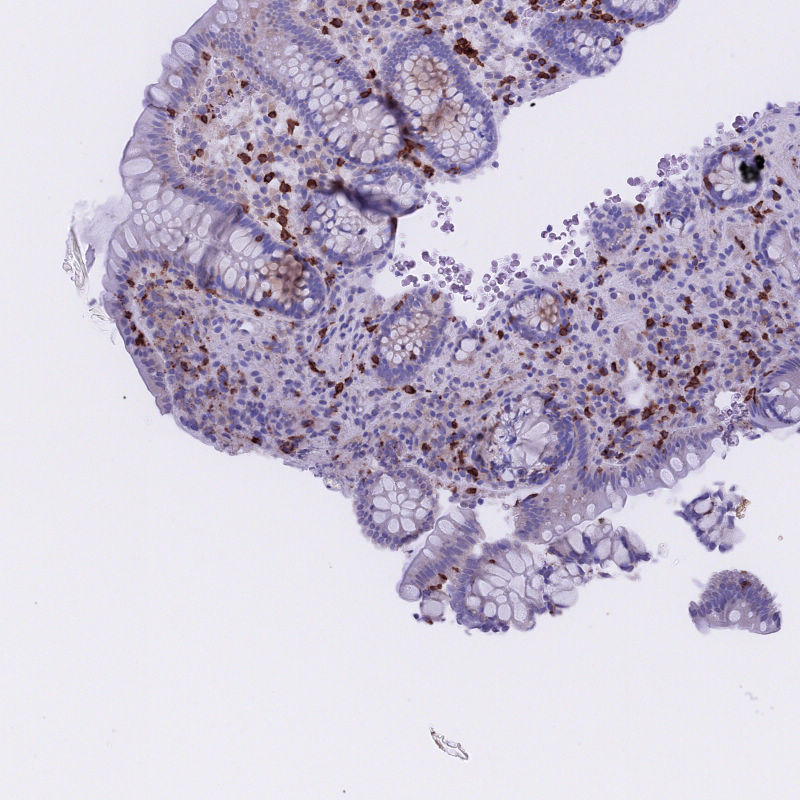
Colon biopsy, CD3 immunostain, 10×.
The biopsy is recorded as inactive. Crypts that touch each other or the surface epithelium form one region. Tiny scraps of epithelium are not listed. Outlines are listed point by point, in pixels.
Epithelium makes up about 45% of the tissue, in 13 regions, 4 cut by the border.
Epithelium:
(438, 32) (413, 30) (392, 45) (380, 64) (380, 92) (311, 25) (304, 0) (216, 0) (172, 42) (160, 77) (143, 92) (118, 172) (129, 212) (108, 240) (99, 297) (162, 415) (173, 410) (166, 370) (133, 307) (137, 279) (147, 267) (295, 321) (315, 318) (327, 299) (307, 256) (239, 204) (192, 182) (181, 164) (176, 125) (213, 62) (233, 62) (325, 149) (357, 167) (348, 183) (305, 191) (296, 223) (328, 262) (361, 269) (392, 250) (399, 219) (428, 198) (425, 179) (399, 161) (408, 144) (451, 178) (479, 172) (498, 149) (492, 101)
(531, 31) (540, 49) (586, 77) (608, 73) (621, 57) (617, 34) (604, 23) (579, 14) (551, 14)
(597, 0) (615, 16) (637, 25) (651, 25) (661, 22) (679, 2) (679, 0)
(674, 181) (659, 196) (657, 212) (667, 226) (679, 233) (687, 227) (696, 213) (696, 204) (692, 190) (683, 182)
(722, 147) (703, 162) (705, 189) (723, 206) (740, 207) (752, 202) (763, 189) (762, 162) (752, 151) (739, 145)
(775, 219) (761, 240) (757, 258) (778, 287) (799, 304) (799, 226)
(433, 286) (414, 289) (396, 300) (372, 342) (370, 365) (375, 376) (391, 388) (410, 382) (439, 354) (453, 319) (449, 295)
(477, 328) (462, 334) (455, 341) (452, 353) (452, 362) (455, 365) (464, 366) (469, 364) (485, 348) (485, 338)
(516, 295) (506, 308) (506, 316) (520, 336) (533, 343) (554, 344) (567, 335) (571, 313) (557, 292) (537, 286)
(799, 355) (780, 361) (762, 379) (748, 405) (749, 416) (756, 423) (776, 429) (799, 424)
(723, 428) (691, 427) (649, 442) (620, 465) (600, 465) (578, 412) (537, 389) (517, 390) (504, 402) (489, 468) (495, 488) (521, 494) (510, 536) (485, 542) (478, 514) (460, 507) (443, 513) (433, 481) (412, 466) (364, 475) (353, 511) (363, 535) (381, 549) (407, 549) (426, 538) (396, 587) (401, 599) (430, 600) (445, 587) (467, 629) (528, 632) (537, 616) (561, 616) (577, 587) (610, 562) (631, 573) (651, 560) (627, 528) (602, 514) (629, 496) (672, 489) (701, 469) (725, 440)
(710, 490) (698, 495) (685, 507) (683, 519) (703, 547) (709, 551) (725, 552) (735, 545) (735, 502) (722, 489)
(689, 607) (689, 617) (699, 629) (742, 628) (770, 634) (780, 627) (780, 614) (769, 592) (745, 571) (714, 576)